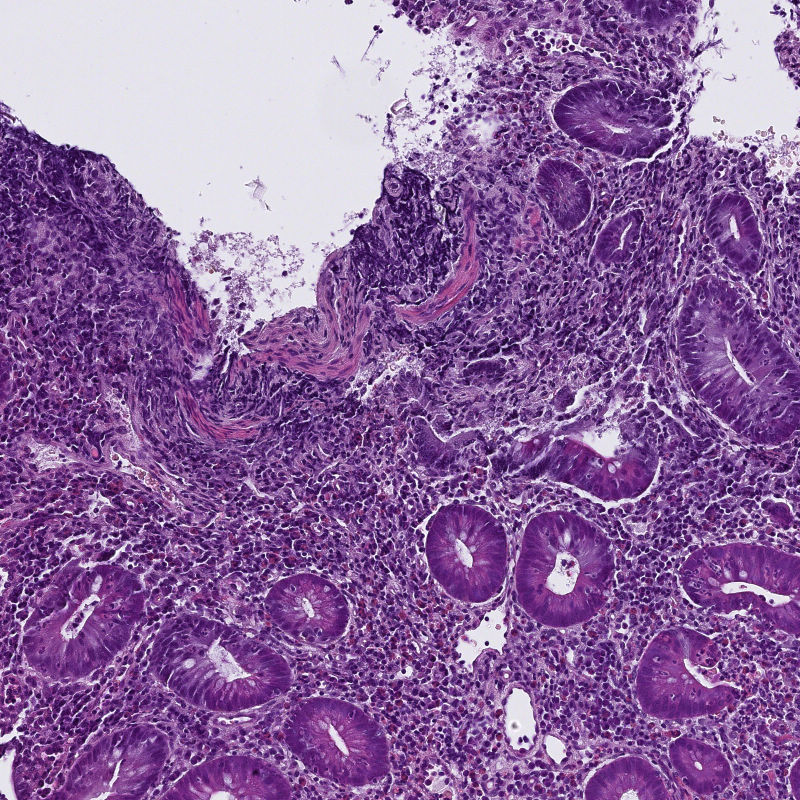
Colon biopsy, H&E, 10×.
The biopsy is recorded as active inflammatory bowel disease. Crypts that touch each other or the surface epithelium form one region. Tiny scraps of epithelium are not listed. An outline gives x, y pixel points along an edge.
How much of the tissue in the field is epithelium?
About 20%.
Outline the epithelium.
(554, 111) (566, 134) (623, 159) (649, 157) (672, 136) (672, 113) (665, 102) (625, 82) (583, 84) (569, 91)
(620, 0) (627, 11) (654, 28) (672, 23) (688, 0)
(547, 160) (538, 172) (536, 189) (555, 223) (566, 230) (578, 225) (590, 210) (591, 185) (571, 163)
(642, 210) (629, 210) (608, 224) (595, 248) (595, 254) (600, 260) (608, 264) (619, 264) (631, 258) (645, 223)
(716, 195) (704, 216) (706, 231) (720, 253) (741, 272) (751, 273) (758, 268) (763, 247) (755, 213) (747, 199) (737, 193)
(0, 354) (0, 409) (9, 396) (12, 369) (11, 362)
(401, 370) (391, 389) (396, 415) (410, 430) (420, 463) (434, 471) (447, 470) (462, 448) (480, 440) (483, 434) (477, 429) (459, 431) (433, 386) (418, 374)
(509, 369) (506, 364) (497, 360) (479, 361) (466, 367) (455, 381) (458, 386) (466, 389) (493, 388) (506, 378)
(700, 280) (677, 324) (688, 385) (742, 438) (786, 441) (799, 428) (799, 365) (735, 290) (716, 277)
(443, 507) (431, 522) (426, 556) (433, 575) (449, 594) (479, 603) (492, 597) (503, 584) (509, 569) (509, 546) (504, 530) (492, 515) (471, 504)
(658, 460) (647, 445) (605, 457) (584, 443) (581, 432) (607, 409) (600, 404) (570, 425) (529, 440) (512, 440) (493, 460) (493, 470) (527, 480) (548, 477) (614, 502) (645, 491) (655, 476)
(539, 515) (525, 530) (516, 588) (532, 617) (565, 628) (604, 606) (615, 559) (602, 531) (572, 512); excluding (556, 567) (559, 569) (561, 574) (571, 577) (574, 573) (577, 574) (572, 590) (565, 594) (557, 593) (549, 586) (549, 576)
(763, 502) (762, 504) (763, 508) (770, 515) (771, 519) (776, 524) (786, 525) (791, 521) (792, 519) (791, 511) (785, 504) (781, 502) (772, 502) (768, 500)
(128, 571) (101, 565) (61, 572) (26, 625) (22, 648) (30, 665) (53, 678) (78, 679) (110, 663) (129, 642) (145, 604) (141, 584)
(149, 657) (154, 675) (176, 694) (222, 713) (262, 705) (292, 681) (286, 662) (234, 625) (193, 613) (169, 621)
(273, 587) (265, 600) (268, 615) (295, 638) (315, 646) (334, 641) (344, 632) (350, 616) (348, 604) (327, 579) (301, 573)
(663, 632) (647, 650) (637, 674) (636, 691) (644, 709) (675, 720) (711, 715) (731, 704) (737, 694) (732, 687) (705, 686) (688, 669) (709, 650) (707, 639) (686, 628)
(680, 571) (695, 603) (719, 613) (753, 607) (765, 622) (799, 633) (798, 557) (755, 544) (707, 546)
(167, 739) (149, 725) (104, 737) (86, 749) (64, 787) (46, 797) (39, 796) (24, 777) (23, 748) (16, 738) (0, 745) (0, 757) (16, 748) (12, 781) (17, 799) (96, 799) (103, 794) (106, 799) (141, 799) (161, 777) (169, 753)
(291, 789) (284, 776) (266, 761) (232, 755) (191, 770) (162, 799) (211, 799) (220, 792) (230, 799) (290, 799)
(284, 725) (285, 742) (321, 777) (359, 787) (381, 779) (389, 770) (390, 751) (384, 731) (358, 707) (318, 697) (302, 703)
(585, 790) (585, 799) (622, 799) (628, 793) (638, 799) (672, 799) (658, 773) (638, 757) (614, 761) (600, 770)
(671, 746) (671, 761) (681, 779) (691, 790) (701, 795) (709, 795) (721, 791) (728, 785) (732, 776) (731, 768) (719, 750) (685, 737) (678, 739)